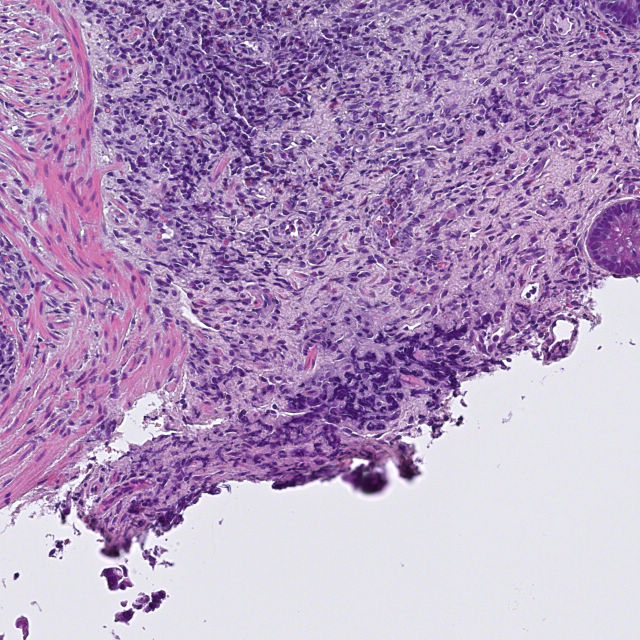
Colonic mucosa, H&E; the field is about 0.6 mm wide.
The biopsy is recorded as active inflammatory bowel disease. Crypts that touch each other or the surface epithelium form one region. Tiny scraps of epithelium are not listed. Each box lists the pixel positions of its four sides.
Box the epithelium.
left=595, top=0, right=639, bottom=31
left=587, top=199, right=639, bottom=278
left=100, top=564, right=133, bottom=591
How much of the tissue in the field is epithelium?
Under 5%.